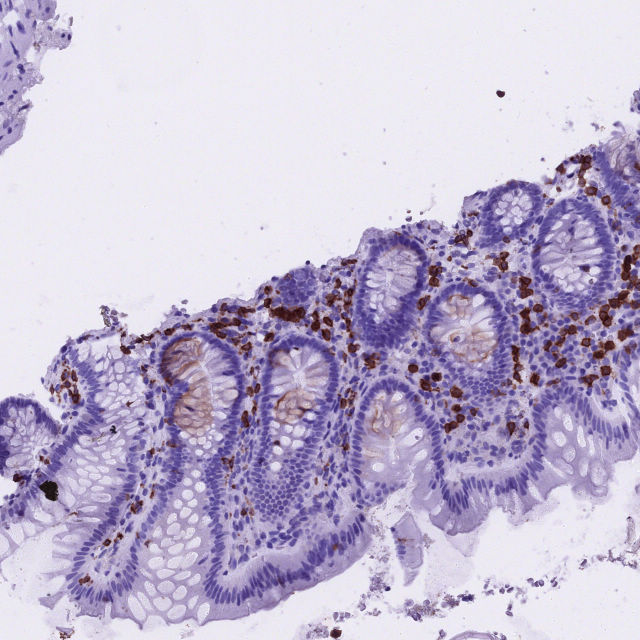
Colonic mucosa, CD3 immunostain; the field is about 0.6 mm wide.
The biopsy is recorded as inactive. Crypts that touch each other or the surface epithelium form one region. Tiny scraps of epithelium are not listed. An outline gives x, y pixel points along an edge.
Epithelium makes up about 55% of the tissue, in 9 regions, 2 cut by the border.
Epithelium:
398,231 372,240 358,278 355,319 361,339 375,349 395,348 412,330 429,265 423,248
535,184 512,180 491,191 480,212 482,247 501,247 527,232 542,207 541,191
567,197 544,218 531,267 558,306 583,315 600,303 610,287 614,246 598,209
615,131 591,147 592,160 639,238 639,150 630,136
0,559 53,531 51,558 57,567 45,577 64,579 41,599 44,607 52,610 65,596 81,615 102,623 128,619 141,628 156,616 169,626 186,621 205,626 271,610 343,573 383,536 385,527 376,512 395,494 407,493 413,510 448,536 477,530 497,508 522,524 554,489 566,485 598,502 609,492 614,466 639,452 639,337 614,359 626,415 605,414 574,386 556,382 532,406 530,446 519,461 455,477 449,474 440,425 420,397 397,379 376,382 360,402 354,422 347,514 296,550 271,554 231,575 226,570 226,474 238,439 245,377 229,345 199,330 178,334 159,355 158,371 169,391 162,477 114,572 100,578 93,571 95,554 136,490 153,395 139,359 109,344 100,354 94,352 92,344 99,338 85,333 64,347 85,387 84,411 62,434 45,408 31,399 10,397 0,404 0,473 19,486 0,506 0,536 7,544
302,335 269,351 261,379 261,429 248,473 248,502 269,525 284,523 303,508 339,387 333,352
309,267 294,269 281,279 278,291 286,302 290,304 303,303 314,294 317,282 314,272
455,283 429,305 423,335 444,370 484,408 498,403 512,386 511,330 490,290 473,282
405,517 394,524 390,532 396,558 405,571 416,571 423,560 423,533 414,518